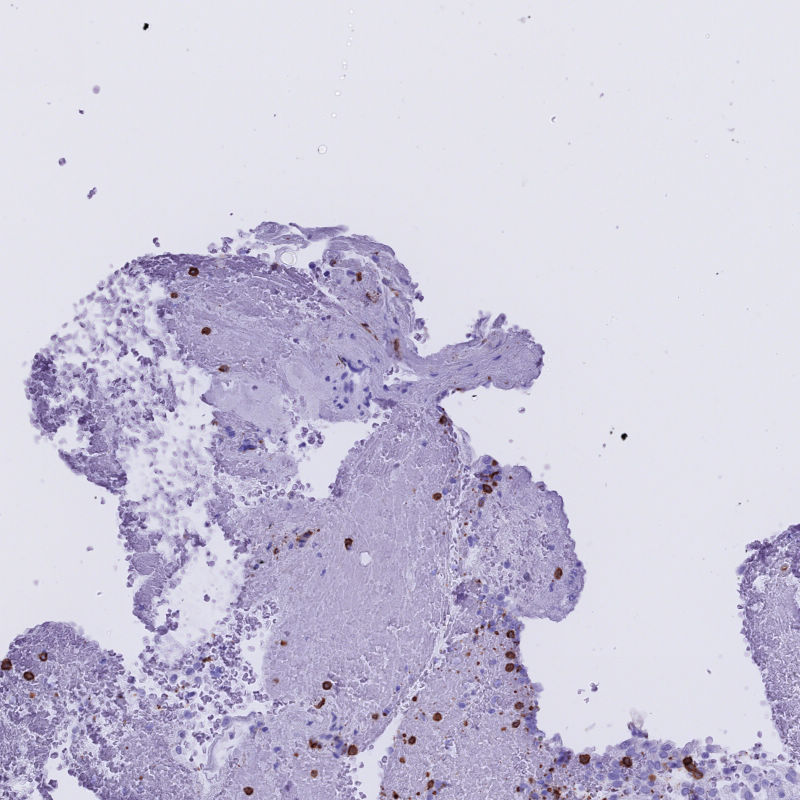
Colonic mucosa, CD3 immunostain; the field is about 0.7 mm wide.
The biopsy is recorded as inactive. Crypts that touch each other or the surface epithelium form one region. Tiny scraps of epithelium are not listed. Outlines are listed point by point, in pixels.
There is no epithelium in this field.